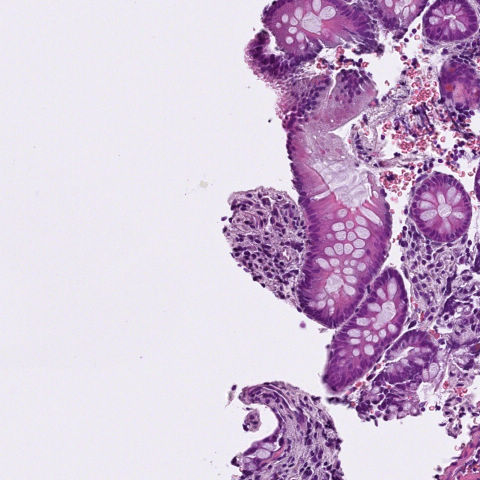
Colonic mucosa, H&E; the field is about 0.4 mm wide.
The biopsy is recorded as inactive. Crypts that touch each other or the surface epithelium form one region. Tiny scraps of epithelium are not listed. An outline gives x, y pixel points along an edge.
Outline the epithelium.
276,0 246,55 253,71 279,90 292,182 307,221 296,289 299,306 319,324 340,328 323,380 332,391 341,391 383,358 386,366 359,392 357,416 376,426 379,418 419,416 427,405 417,393 422,383 466,382 479,374 479,283 463,286 444,301 437,318 446,330 443,337 405,330 410,311 405,282 393,268 379,272 393,232 384,188 371,177 369,198 352,207 337,197 317,168 343,155 334,131 362,111 376,85 362,70 313,75 308,67 323,49 371,53 378,43 375,19 385,29 403,31 421,17 429,40 451,44 476,32 478,16 467,0
451,61 441,70 439,77 441,91 459,107 470,108 479,100 478,76 468,65
436,173 410,198 410,215 426,237 447,244 466,234 474,208 461,182 451,175
281,427 279,426 270,436 257,441 245,453 244,471 247,474 260,472 273,461 279,445
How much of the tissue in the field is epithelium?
About 50%.